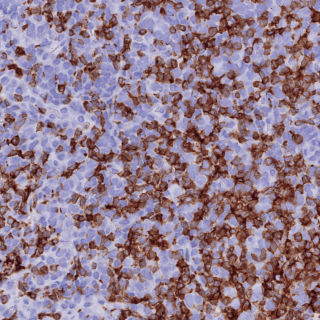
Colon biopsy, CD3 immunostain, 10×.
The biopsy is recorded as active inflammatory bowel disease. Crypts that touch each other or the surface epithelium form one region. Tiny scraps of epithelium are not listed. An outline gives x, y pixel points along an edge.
There is no epithelium in this field.